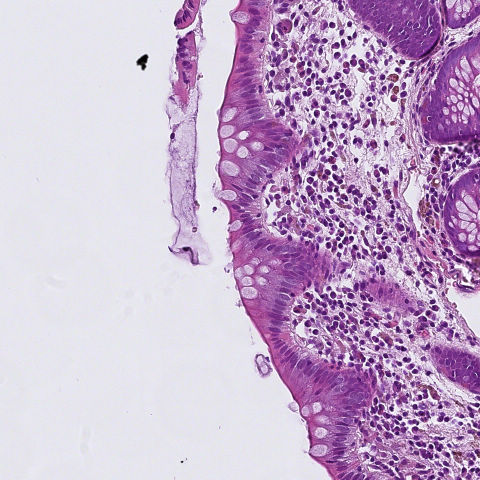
Colonic mucosa, H&E; the field is about 0.4 mm wide.
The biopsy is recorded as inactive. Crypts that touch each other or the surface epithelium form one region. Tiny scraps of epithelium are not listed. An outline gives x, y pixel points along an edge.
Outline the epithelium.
202,0 185,0 174,19 175,27 186,31 178,39 175,57 178,73 175,93 182,99 190,95 197,81 200,53 197,47 197,33 190,26 200,11
239,0 231,16 235,51 217,127 220,200 229,214 235,283 306,423 312,458 331,479 386,479 361,462 355,441 372,398 369,375 330,364 293,335 293,304 329,265 315,247 276,237 265,226 264,188 294,156 298,140 265,95 272,0
346,0 397,52 416,61 436,51 445,27 460,29 479,17 479,0 440,0 440,15 429,0
479,32 448,54 419,110 423,130 434,142 479,138
479,168 465,174 450,189 442,212 454,248 473,259 479,258
362,287 381,304 404,311 413,310 415,304 410,294 398,282 392,279 366,279
431,349 433,364 445,378 459,387 479,394 479,358 463,348 437,344
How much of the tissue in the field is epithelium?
About 35%.